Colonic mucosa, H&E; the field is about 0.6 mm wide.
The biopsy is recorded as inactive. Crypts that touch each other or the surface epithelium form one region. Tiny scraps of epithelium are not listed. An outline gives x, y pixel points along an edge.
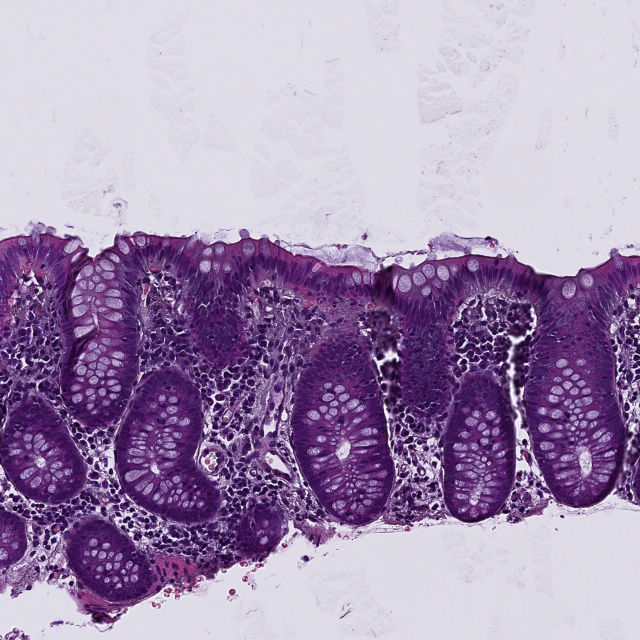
Epithelium:
0,241 0,325 23,278 35,274 50,283 64,340 62,396 88,426 114,421 139,373 138,304 147,273 178,280 198,348 223,365 247,350 244,311 263,284 313,302 354,300 389,309 404,330 405,396 427,403 449,390 446,329 459,308 477,294 498,292 526,301 536,315 524,405 534,456 552,494 565,505 590,507 612,492 623,470 628,439 610,329 621,302 639,290 639,255 614,255 573,276 557,276 512,257 472,253 410,267 330,265 251,237 210,242 137,231 92,256 77,238 50,232
165,369 155,372 134,399 117,436 115,465 123,489 137,504 170,520 195,524 217,512 221,497 196,463 205,423 198,390 180,372
343,325 327,333 302,372 292,440 301,472 327,512 361,527 384,510 396,470 370,348
489,373 465,378 443,437 444,501 453,517 469,524 499,513 516,475 511,402
0,510 0,569 17,563 25,554 28,533 19,517
28,401 14,411 1,437 2,466 24,495 57,504 81,490 87,470 53,409 43,401
265,505 251,510 238,527 236,546 247,558 268,555 282,539 282,519 276,511
77,524 68,537 66,557 90,592 120,605 139,603 154,592 157,572 115,526 97,517
Epithelium makes up about 55% of the tissue, in 8 regions, 3 cut by the border.